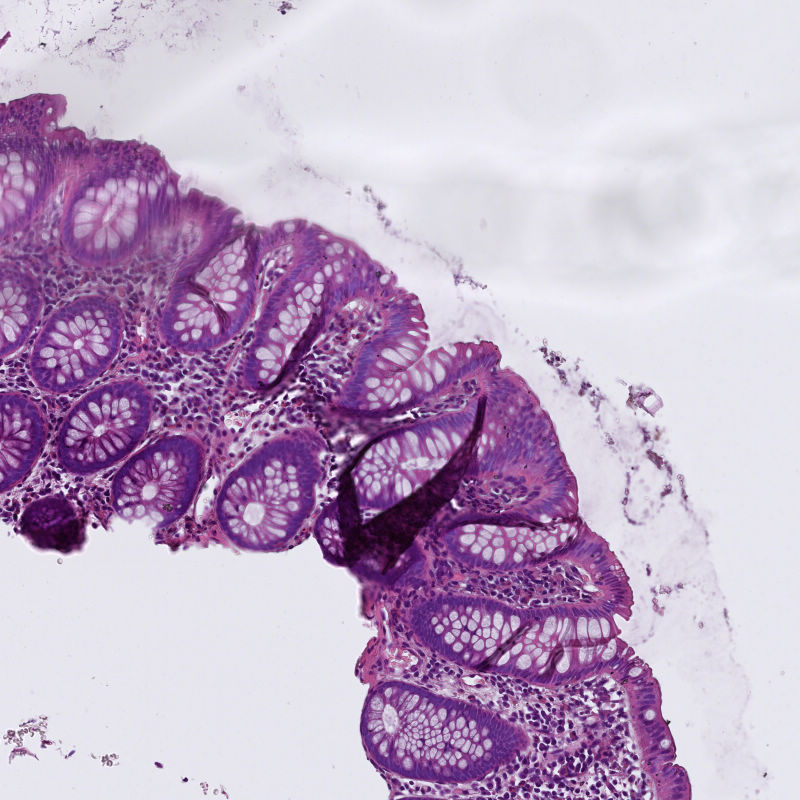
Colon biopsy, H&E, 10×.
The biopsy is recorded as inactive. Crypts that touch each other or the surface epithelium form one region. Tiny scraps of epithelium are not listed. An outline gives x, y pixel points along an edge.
Epithelium:
(0, 103) (0, 243) (27, 228) (63, 181) (67, 194) (59, 239) (85, 266) (120, 263) (158, 232) (173, 233) (188, 221) (199, 224) (198, 244) (179, 266) (156, 316) (173, 350) (197, 355) (238, 335) (254, 314) (263, 261) (283, 253) (285, 272) (265, 300) (240, 366) (249, 389) (266, 395) (282, 386) (331, 318) (351, 302) (373, 305) (382, 327) (358, 348) (333, 406) (340, 417) (354, 423) (391, 418) (438, 398) (459, 381) (478, 380) (479, 394) (464, 408) (388, 427) (349, 458) (340, 495) (313, 525) (322, 554) (365, 581) (392, 590) (419, 588) (429, 569) (420, 546) (390, 533) (366, 536) (362, 511) (433, 502) (462, 478) (524, 474) (538, 486) (539, 499) (503, 513) (460, 514) (441, 536) (451, 556) (495, 573) (571, 561) (589, 575) (595, 590) (584, 602) (538, 608) (432, 594) (410, 610) (409, 630) (431, 652) (474, 672) (546, 688) (609, 676) (628, 699) (656, 799) (692, 799) (663, 716) (659, 682) (621, 637) (616, 615) (628, 619) (632, 611) (629, 577) (608, 542) (580, 515) (578, 483) (549, 414) (529, 386) (501, 366) (496, 346) (459, 341) (429, 351) (418, 298) (357, 244) (300, 218) (270, 226) (247, 223) (233, 208) (191, 187) (157, 149) (90, 137) (63, 125) (67, 104) (58, 95)
(6, 262) (0, 262) (0, 359) (25, 344) (42, 307) (34, 278)
(115, 300) (85, 296) (63, 306) (46, 322) (30, 358) (32, 377) (40, 388) (64, 394) (91, 382) (109, 367) (124, 333) (124, 316)
(143, 385) (120, 380) (101, 386) (68, 413) (56, 440) (64, 468) (81, 476) (92, 475) (115, 465) (137, 447) (153, 416) (153, 399)
(17, 392) (0, 393) (0, 494) (31, 473) (47, 440) (46, 420)
(26, 509) (21, 518) (21, 529) (33, 543) (45, 549) (62, 552) (80, 547) (84, 530) (76, 511) (68, 501) (51, 496) (34, 502)
(185, 435) (165, 436) (145, 447) (117, 472) (111, 486) (112, 513) (127, 522) (148, 520) (162, 543) (173, 542) (174, 525) (188, 512) (204, 477) (202, 446)
(314, 432) (296, 429) (267, 442) (225, 480) (214, 512) (236, 546) (255, 553) (282, 550) (307, 520) (321, 478) (323, 443)
(360, 717) (367, 753) (382, 768) (412, 780) (447, 785) (479, 780) (521, 756) (529, 744) (522, 729) (494, 711) (400, 680) (374, 687)
Epithelium makes up about 55% of the tissue, in 9 regions, 3 cut by the border.